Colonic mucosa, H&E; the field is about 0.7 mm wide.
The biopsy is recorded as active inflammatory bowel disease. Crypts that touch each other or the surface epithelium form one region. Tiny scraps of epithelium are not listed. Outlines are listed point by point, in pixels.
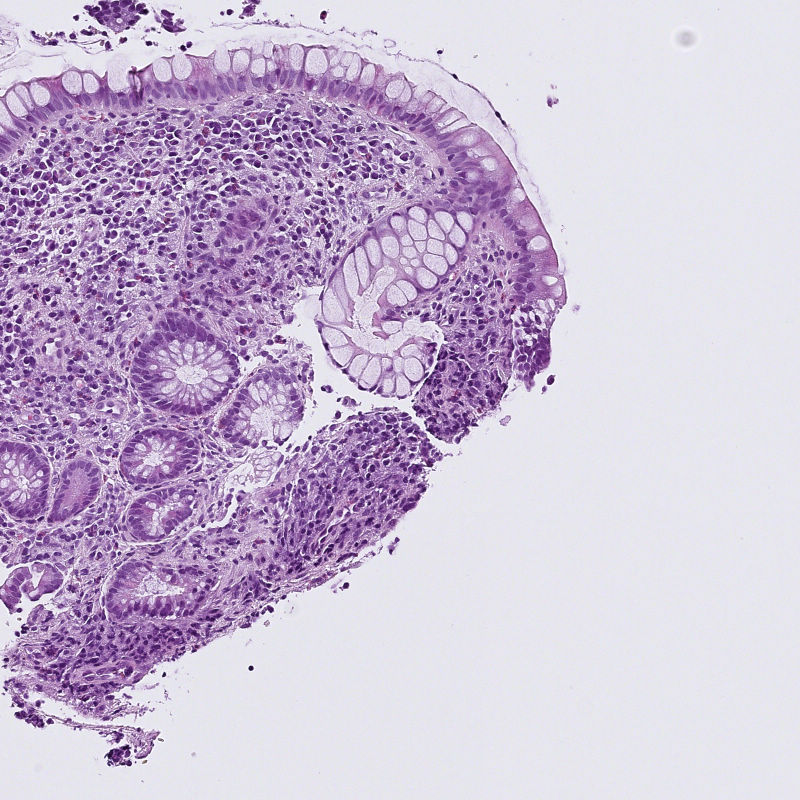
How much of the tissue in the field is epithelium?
About 30%.
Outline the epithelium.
0,97 0,162 63,114 128,113 273,91 304,92 396,123 435,153 448,182 435,195 369,227 326,281 313,321 333,366 360,391 415,400 435,370 437,343 411,335 391,356 374,354 343,327 354,326 377,278 393,275 376,301 371,325 383,340 402,331 407,310 449,281 484,229 498,234 510,252 510,376 529,391 550,362 551,329 567,290 537,209 493,138 431,88 418,95 402,71 386,72 356,51 265,40 261,47 243,45 223,55 214,50 206,56 164,56 140,69 133,66 126,84 121,72 97,76 70,67 18,82
93,13 100,25 112,30 133,26 139,20 140,7 132,0 105,0
168,312 154,325 135,357 132,383 154,408 183,417 205,415 240,377 239,361 210,331 181,314; excluding 176,370 183,366 199,366 208,374 199,383 189,384 178,378
283,368 265,370 247,381 221,418 219,428 235,448 277,449 298,428 306,407 297,379; excluding 258,408 270,409 274,412 275,417 271,420 271,434 265,433 262,430 258,431 251,424 251,416
0,442 0,506 20,519 42,515 51,481 50,468 30,446
94,462 79,458 72,461 64,469 61,475 61,485 49,514 50,520 60,523 78,515 97,498 103,483 103,475
195,440 166,427 137,433 125,445 119,460 121,473 141,487 179,477 198,462 200,449
196,490 177,485 138,498 127,515 134,537 148,543 165,539 193,514 198,502
60,570 50,563 36,562 29,567 20,565 0,585 0,600 12,614 23,596 34,602 55,592 64,580
104,603 111,617 125,623 188,615 210,597 216,575 197,565 132,560 110,581